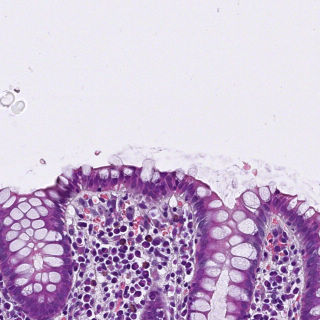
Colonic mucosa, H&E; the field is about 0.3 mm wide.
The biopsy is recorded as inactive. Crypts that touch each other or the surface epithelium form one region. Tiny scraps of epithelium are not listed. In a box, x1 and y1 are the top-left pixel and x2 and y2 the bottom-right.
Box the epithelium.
x1=0 y1=163 x2=319 y2=319
x1=141 y1=289 x2=168 y2=319
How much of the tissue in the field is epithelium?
About 50%.